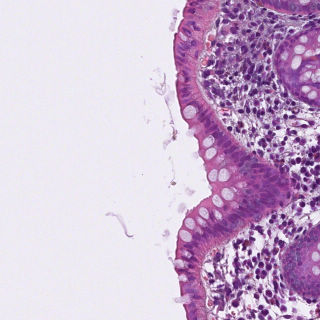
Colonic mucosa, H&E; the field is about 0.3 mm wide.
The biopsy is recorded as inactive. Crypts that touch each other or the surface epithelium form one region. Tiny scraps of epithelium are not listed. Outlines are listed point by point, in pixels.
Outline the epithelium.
186,0 173,41 180,114 197,141 210,194 183,220 173,265 186,319 212,319 203,282 207,255 285,205 291,186 233,136 204,97 199,63 221,0
254,0 261,5 293,15 319,13 319,0
308,24 277,48 273,66 295,98 319,110 319,24
319,223 294,241 281,261 282,276 290,290 304,298 319,299
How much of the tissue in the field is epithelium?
About 45%.